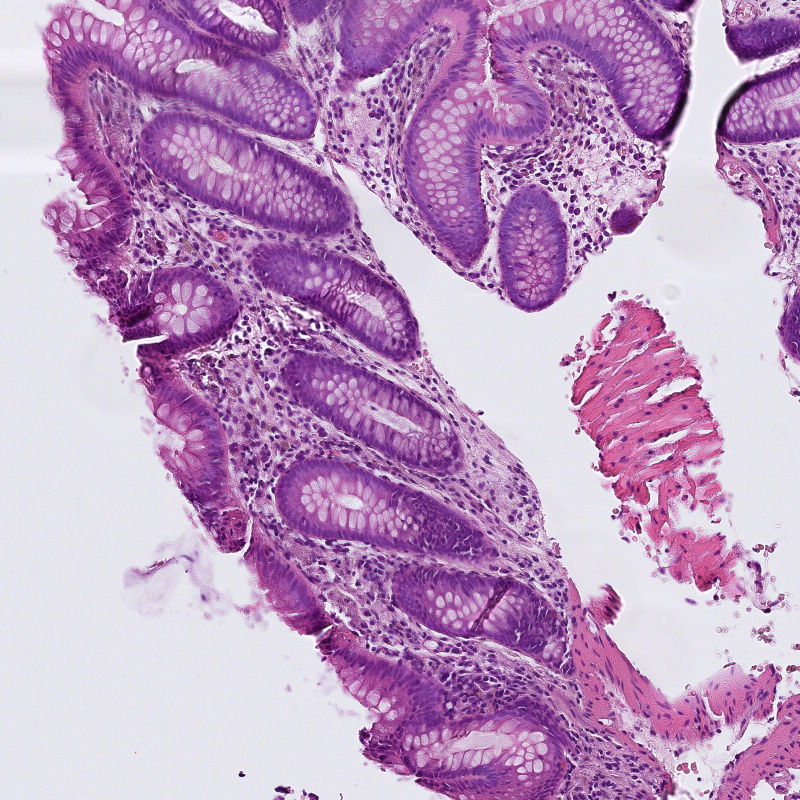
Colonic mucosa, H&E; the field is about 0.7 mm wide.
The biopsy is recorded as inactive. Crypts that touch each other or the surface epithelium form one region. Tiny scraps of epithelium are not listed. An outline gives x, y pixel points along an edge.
Epithelium makes up about 50% of the tissue, in 13 regions, 6 cut by the border.
Epithelium:
(62, 7) (44, 30) (50, 92) (63, 119) (58, 157) (87, 207) (56, 201) (44, 213) (66, 245) (63, 252) (75, 271) (106, 300) (123, 336) (131, 341) (163, 337) (138, 346) (138, 371) (158, 423) (182, 442) (179, 450) (163, 453) (178, 487) (214, 541) (226, 552) (242, 552) (280, 618) (316, 639) (345, 690) (367, 710) (373, 723) (360, 739) (369, 759) (415, 776) (452, 799) (554, 799) (568, 742) (543, 701) (524, 696) (487, 712) (456, 717) (435, 681) (373, 656) (336, 625) (303, 577) (250, 528) (232, 485) (223, 426) (174, 370) (176, 360) (233, 328) (240, 308) (231, 290) (188, 267) (138, 276) (126, 272) (126, 240) (135, 211) (99, 143) (90, 104) (91, 74) (108, 72) (156, 100) (182, 102) (262, 134) (303, 142) (315, 132) (320, 116) (302, 83) (263, 58) (278, 52) (285, 24) (274, 0) (176, 0) (195, 29) (160, 0) (93, 0) (120, 13) (121, 25) (80, 8); excluding (219, 2) (227, 0) (240, 7) (250, 7) (256, 10) (260, 14) (264, 24) (269, 27) (272, 32) (268, 33) (258, 30) (253, 26) (247, 29) (234, 22) (220, 10)
(141, 133) (153, 172) (213, 209) (311, 239) (341, 234) (352, 218) (350, 199) (329, 178) (209, 117) (159, 111)
(290, 15) (297, 22) (307, 25) (320, 17) (332, 0) (286, 0)
(341, 14) (344, 92) (380, 74) (432, 26) (447, 23) (454, 33) (409, 124) (401, 162) (413, 204) (467, 267) (490, 235) (483, 150) (533, 139) (550, 121) (547, 99) (525, 67) (529, 52) (559, 46) (587, 62) (645, 141) (669, 138) (687, 103) (688, 69) (633, 0) (349, 0)
(799, 60) (745, 82) (725, 104) (717, 121) (718, 135) (742, 146) (799, 138)
(799, 18) (758, 18) (747, 24) (736, 25) (726, 32) (727, 43) (745, 61) (799, 48)
(256, 248) (252, 268) (270, 290) (322, 313) (393, 362) (408, 361) (418, 354) (419, 325) (408, 300) (355, 259) (287, 244)
(530, 186) (504, 207) (497, 258) (511, 301) (537, 312) (551, 306) (564, 290) (570, 239) (557, 202) (545, 190)
(632, 210) (619, 210) (613, 215) (612, 226) (616, 232) (620, 234) (631, 232) (641, 221) (641, 218)
(282, 369) (292, 395) (349, 437) (413, 469) (446, 476) (464, 469) (457, 431) (412, 390) (324, 354) (298, 352)
(799, 292) (793, 298) (790, 308) (781, 320) (782, 328) (779, 337) (787, 352) (799, 360)
(277, 484) (279, 513) (290, 528) (309, 537) (470, 566) (499, 556) (492, 540) (458, 511) (350, 461) (304, 458)
(395, 575) (396, 602) (429, 629) (501, 644) (564, 677) (583, 670) (584, 657) (570, 642) (566, 623) (533, 588) (511, 577) (438, 565) (407, 566)